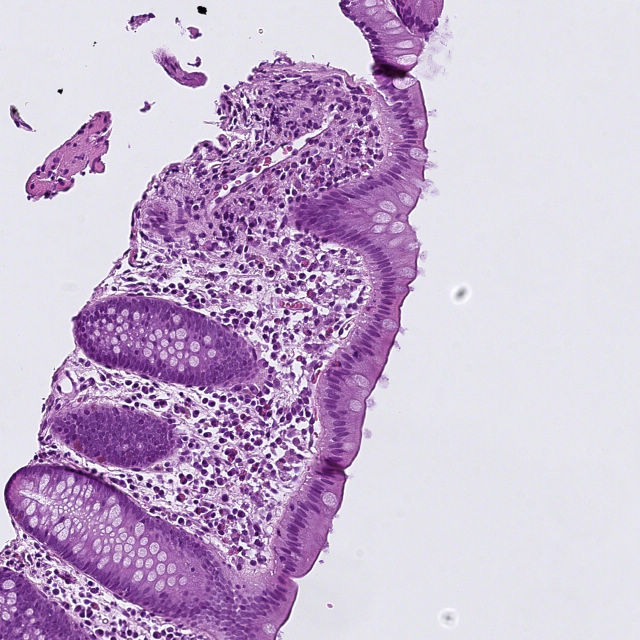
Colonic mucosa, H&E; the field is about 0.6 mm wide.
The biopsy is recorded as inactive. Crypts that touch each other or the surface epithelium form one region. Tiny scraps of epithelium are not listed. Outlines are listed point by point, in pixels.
Epithelium makes up about 45% of the tissue, in 4 regions, 2 cut by the border.
Epithelium:
444,0 339,0 344,15 369,43 382,93 379,113 388,154 369,176 335,186 319,198 303,196 292,210 296,227 362,258 370,292 320,377 316,451 277,522 269,568 241,581 213,545 149,515 127,494 79,468 28,465 8,479 4,501 22,529 130,603 214,639 276,639 298,592 296,580 307,574 325,547 343,502 345,471 361,446 368,400 418,275 419,242 409,215 422,193 428,114 421,85 410,72 439,23
74,319 79,348 109,368 191,388 221,388 259,372 259,358 243,338 173,301 116,295
50,420 51,432 59,441 109,467 149,467 168,458 178,440 174,427 127,406 83,404 60,411
0,567 0,639 94,639 30,580